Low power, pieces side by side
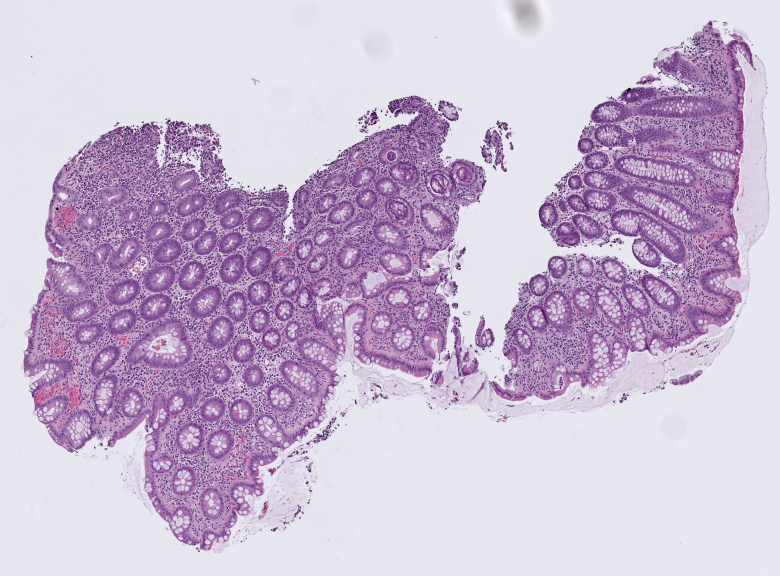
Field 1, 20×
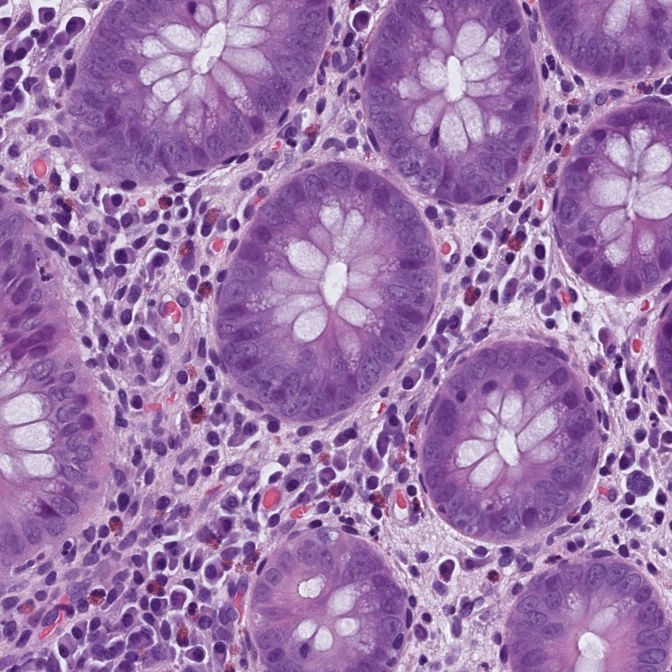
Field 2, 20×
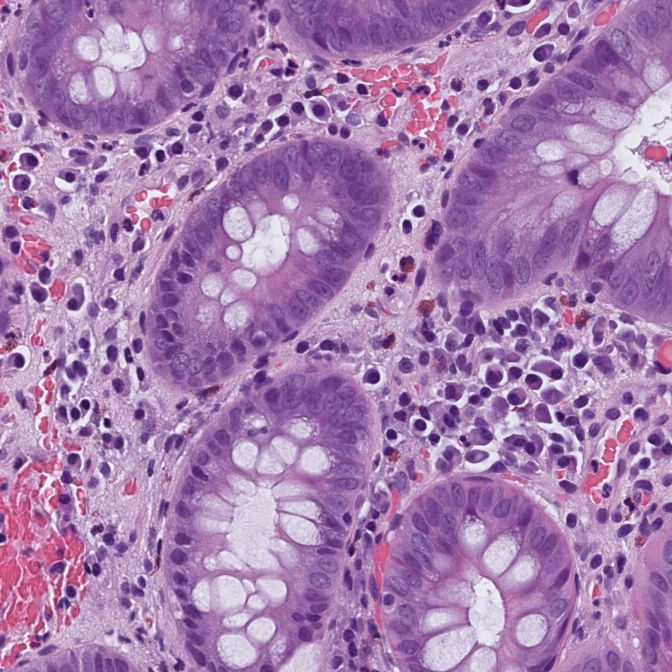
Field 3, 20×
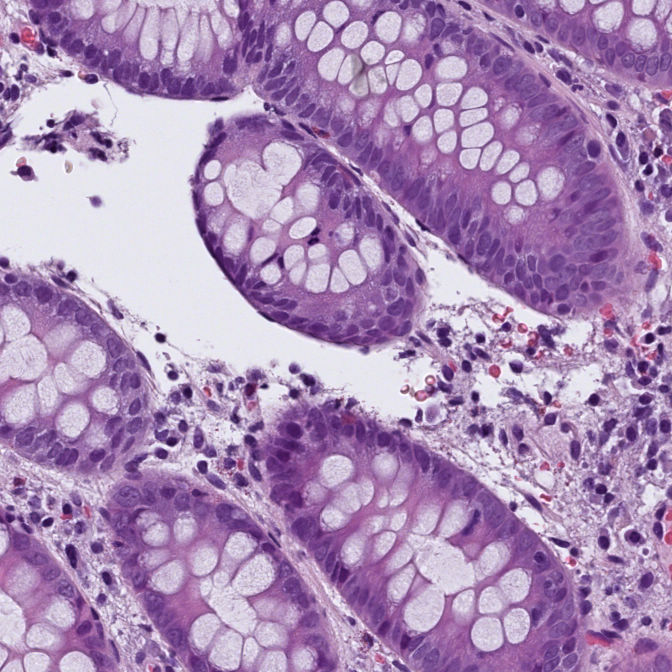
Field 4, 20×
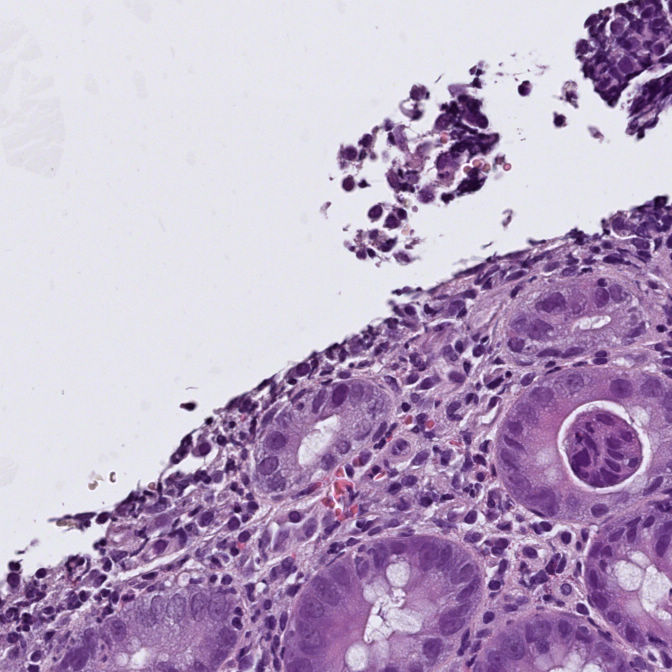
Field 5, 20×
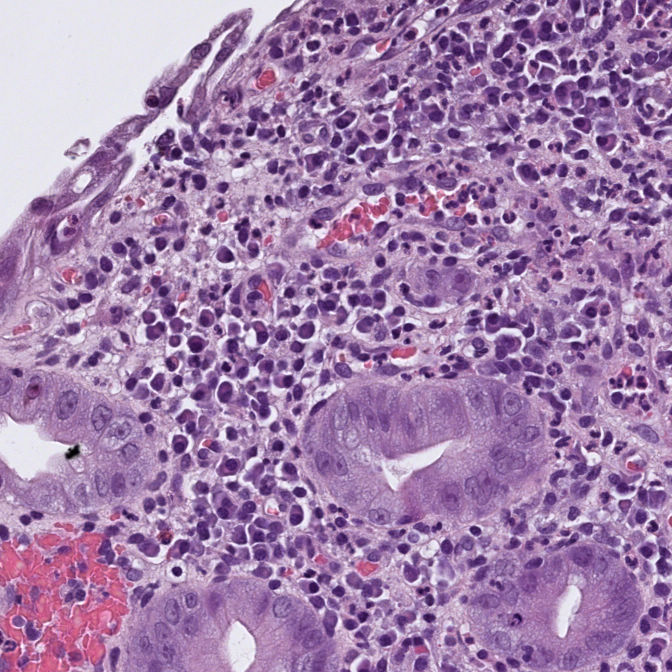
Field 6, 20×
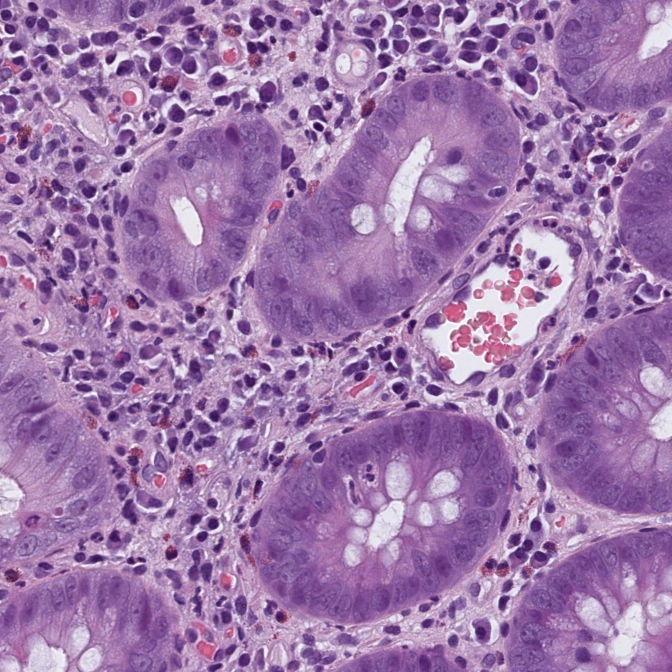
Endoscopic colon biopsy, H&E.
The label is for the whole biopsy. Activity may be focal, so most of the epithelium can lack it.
Active colitis: neutrophils are present within the epithelium.